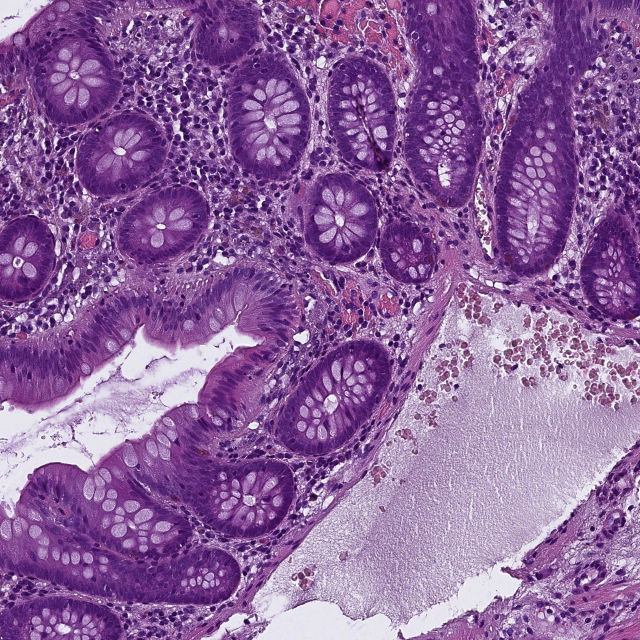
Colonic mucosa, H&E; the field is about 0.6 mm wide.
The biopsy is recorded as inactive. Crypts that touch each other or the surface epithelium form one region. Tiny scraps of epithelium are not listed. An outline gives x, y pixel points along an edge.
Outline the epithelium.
(0, 100) (29, 85) (52, 122) (86, 123) (118, 97) (122, 77) (107, 51) (106, 33) (128, 12) (191, 10) (198, 54) (223, 67) (256, 44) (259, 11) (248, 0) (54, 0) (0, 43)
(150, 118) (125, 112) (87, 136) (78, 151) (76, 171) (88, 191) (107, 198) (126, 195) (160, 170) (166, 141)
(266, 53) (248, 61) (229, 83) (229, 140) (245, 170) (275, 181) (299, 164) (312, 117) (287, 60) (279, 53)
(349, 56) (332, 74) (327, 117) (341, 155) (376, 173) (386, 170) (395, 155) (396, 97) (389, 77) (379, 65) (362, 56)
(397, 0) (416, 66) (405, 160) (432, 199) (455, 209) (471, 196) (486, 143) (477, 0)
(639, 0) (535, 0) (553, 32) (517, 98) (494, 192) (500, 260) (518, 277) (548, 272) (566, 246) (578, 185) (573, 88) (607, 39) (606, 21) (639, 35)
(35, 217) (23, 217) (14, 221) (0, 237) (0, 297) (11, 302) (23, 301) (35, 295) (46, 283) (54, 266) (56, 243) (53, 234) (45, 223)
(201, 194) (189, 187) (169, 187) (145, 196) (116, 226) (120, 250) (146, 266) (188, 252) (210, 221)
(333, 173) (321, 177) (310, 190) (305, 238) (316, 254) (344, 266) (368, 251) (379, 216) (373, 197) (360, 182)
(389, 225) (385, 229) (379, 248) (384, 268) (391, 277) (402, 284) (418, 286) (427, 283) (438, 264) (438, 255) (429, 232) (412, 223)
(609, 212) (591, 237) (582, 261) (581, 284) (586, 298) (602, 316) (629, 322) (639, 316) (636, 241) (626, 219) (617, 212)
(293, 288) (252, 262) (226, 266) (184, 292) (157, 288) (155, 277) (140, 269) (65, 326) (0, 342) (0, 407) (30, 410) (70, 396) (139, 331) (168, 350) (206, 345) (229, 326) (255, 342) (218, 363) (195, 401) (171, 409) (98, 464) (36, 469) (12, 513) (0, 507) (0, 571) (116, 602) (208, 606) (229, 598) (241, 581) (238, 562) (215, 547) (180, 555) (192, 529) (151, 493) (184, 503) (236, 539) (259, 538) (283, 522) (296, 496) (289, 468) (274, 460) (223, 463) (210, 447) (243, 431) (266, 405) (270, 371) (302, 320)
(384, 346) (369, 339) (353, 340) (322, 359) (278, 416) (276, 434) (281, 443) (306, 457) (347, 443) (378, 408) (390, 383) (393, 365)
(0, 616) (0, 639) (121, 639) (124, 632) (106, 607) (69, 596) (21, 602)
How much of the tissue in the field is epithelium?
About 45%.